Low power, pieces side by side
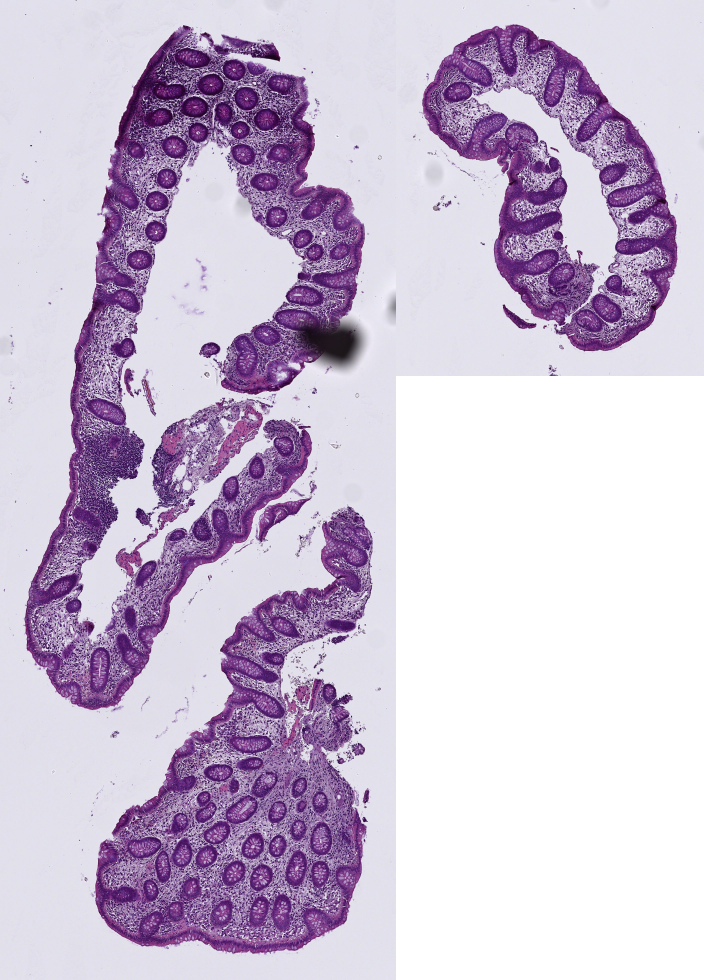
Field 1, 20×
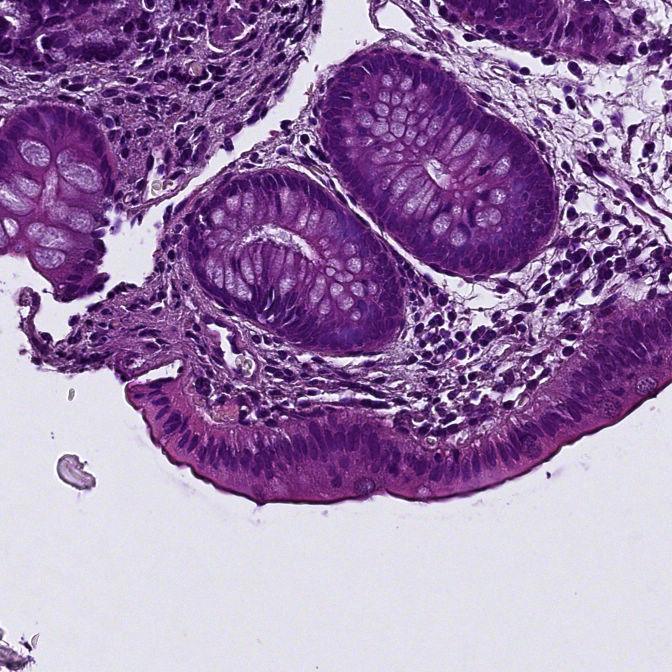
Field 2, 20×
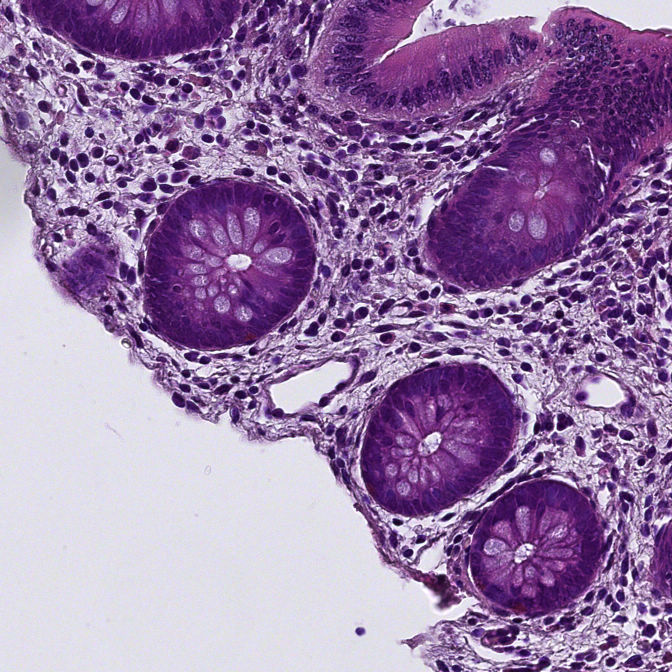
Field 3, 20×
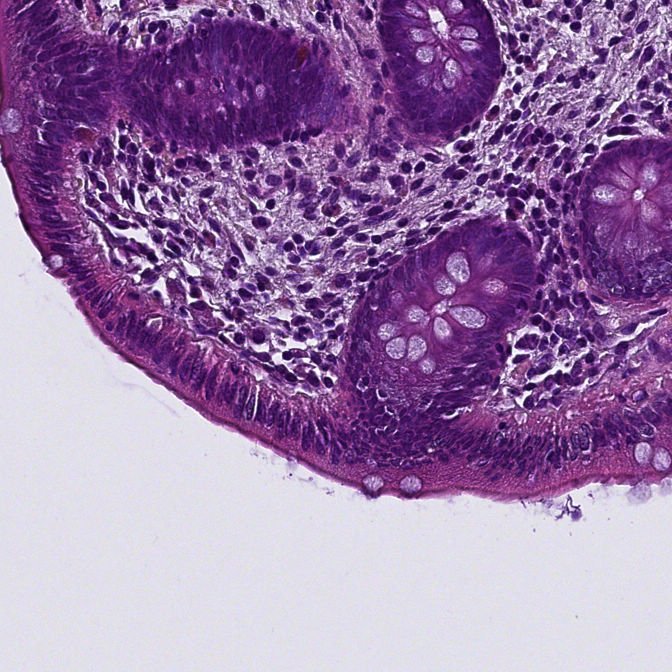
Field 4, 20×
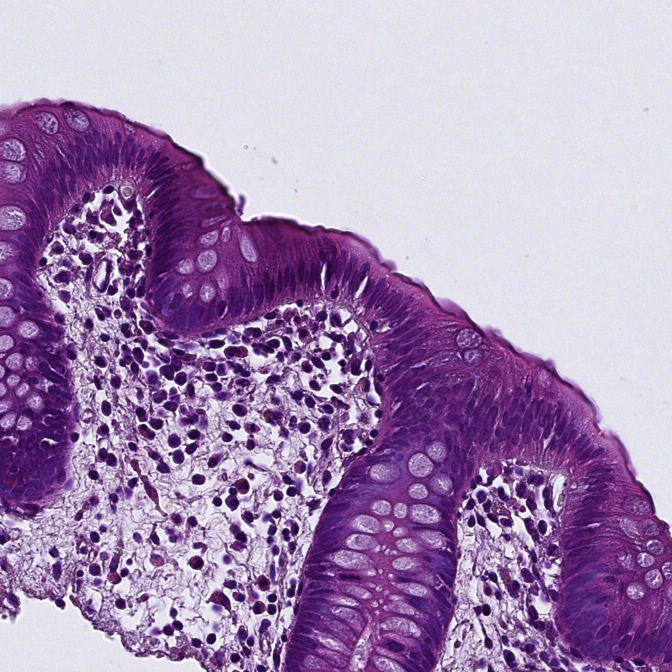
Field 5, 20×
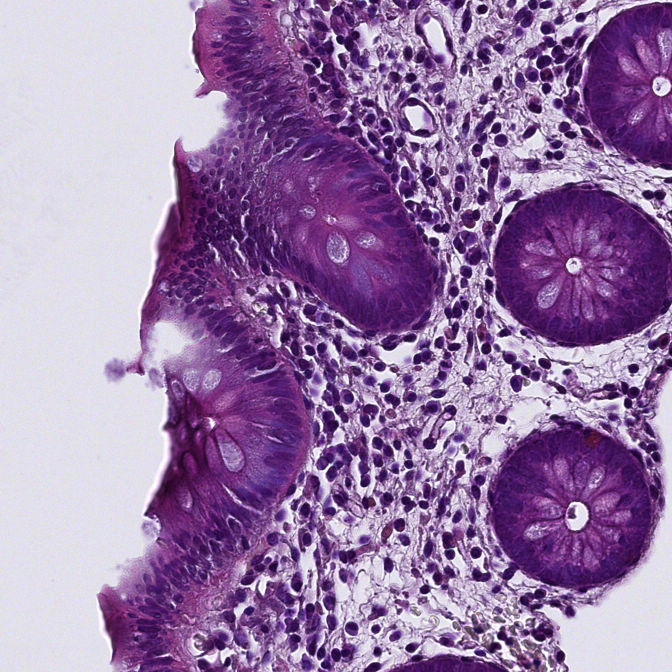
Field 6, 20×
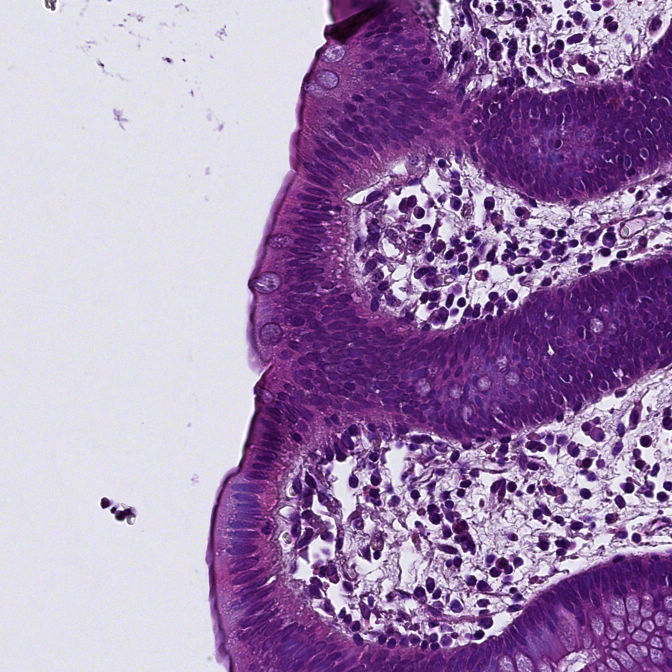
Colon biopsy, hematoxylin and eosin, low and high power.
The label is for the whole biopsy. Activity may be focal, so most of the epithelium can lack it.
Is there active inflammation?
Colonic mucosa without active inflammation.